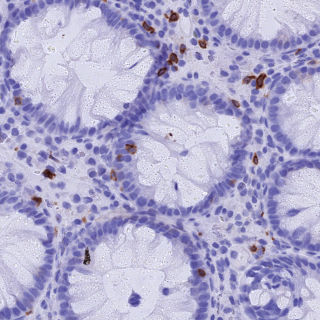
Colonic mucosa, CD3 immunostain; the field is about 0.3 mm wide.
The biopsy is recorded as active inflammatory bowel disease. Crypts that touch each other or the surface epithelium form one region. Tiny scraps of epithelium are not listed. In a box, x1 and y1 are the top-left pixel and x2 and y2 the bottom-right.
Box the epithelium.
x1=0 y1=0 x2=253 y2=218
x1=196 y1=0 x2=319 y2=53
x1=266 y1=65 x2=319 y2=253
x1=0 y1=182 x2=56 y2=319
x1=56 y1=214 x2=211 y2=319
x1=239 y1=254 x2=319 y2=319
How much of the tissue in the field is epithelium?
About 60%.